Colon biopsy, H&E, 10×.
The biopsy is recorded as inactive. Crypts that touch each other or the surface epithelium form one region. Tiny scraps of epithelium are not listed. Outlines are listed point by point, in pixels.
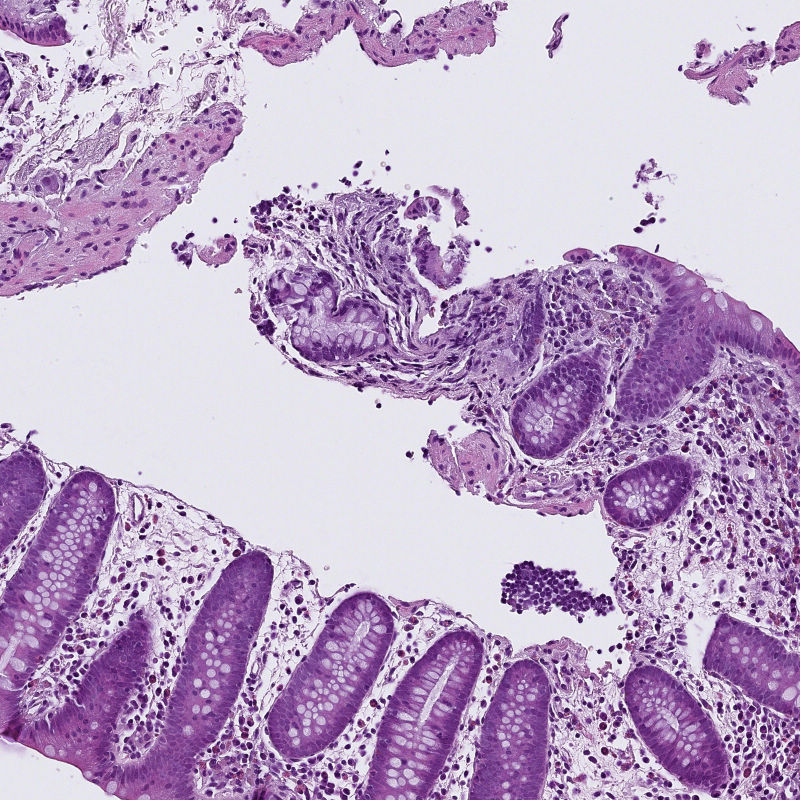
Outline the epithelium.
0,0 0,29 40,47 55,47 70,39 67,20 56,11 59,0
404,215 410,220 426,218 428,220 438,222 441,217 441,205 439,198 442,197 448,200 455,210 454,220 458,227 466,225 468,223 468,218 470,215 468,209 463,203 462,195 458,188 450,190 440,187 436,184 431,185 428,188 432,193 431,195 416,198 407,207
423,227 414,239 411,249 419,273 444,290 459,285 462,282 463,269 469,262 472,243 459,234 448,243 442,255 440,248 432,242 428,228
563,255 564,260 576,265 595,260 599,257 598,254 590,249 582,247 570,250
609,249 623,267 651,280 662,298 651,338 620,385 617,408 624,419 643,424 664,415 709,374 723,349 779,365 799,394 799,350 762,313 716,292 675,261 625,244
271,279 272,309 286,323 292,347 310,362 343,364 394,349 386,312 369,301 342,298 325,269 309,262
540,303 530,303 522,312 522,317 506,352 506,368 509,372 514,373 526,368 537,354 546,316
598,348 554,365 518,399 510,425 514,439 525,454 540,460 553,459 590,426 607,377 606,364
77,474 54,500 4,590 0,736 70,764 108,796 280,799 265,788 241,797 207,798 196,783 198,757 231,715 251,643 270,601 275,570 260,551 233,561 207,595 188,632 165,728 143,759 122,763 115,749 119,716 141,683 154,648 154,628 142,611 129,618 62,708 46,717 26,714 27,682 89,597 117,517 115,494 104,478 93,471
28,453 0,463 0,556 35,515 47,489 41,462
691,465 670,455 618,474 608,483 603,497 606,511 617,523 634,530 665,522 693,491 695,474
376,594 359,592 333,611 272,706 267,733 281,755 300,759 325,749 369,695 396,635 393,612
473,632 443,636 400,682 358,799 428,799 483,667 485,651
501,582 500,601 510,605 511,610 519,614 532,605 539,613 545,614 554,604 580,624 588,610 591,609 598,617 605,615 613,606 609,596 601,594 593,597 589,592 582,591 574,570 553,570 524,561 515,564
722,616 707,643 704,667 759,703 799,720 799,655 757,627
530,659 506,670 484,717 468,799 540,798 547,777 552,690 546,672
633,670 624,683 624,700 640,736 683,784 715,793 726,783 729,758 714,722 666,671 651,665
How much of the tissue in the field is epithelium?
About 35%.